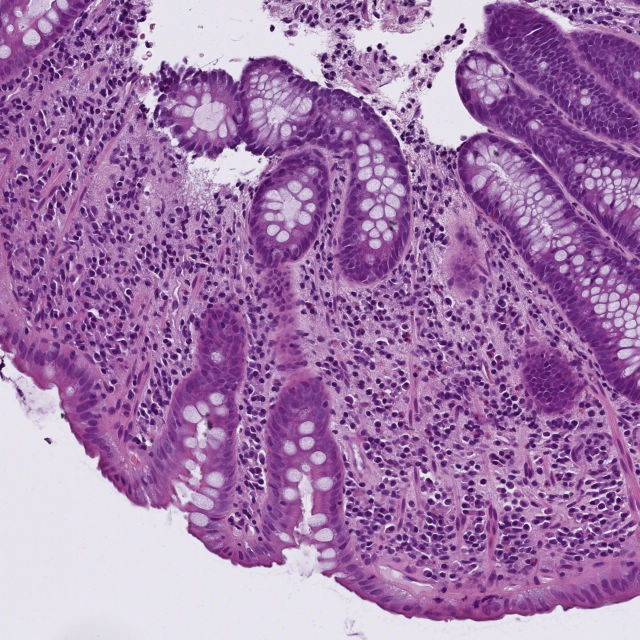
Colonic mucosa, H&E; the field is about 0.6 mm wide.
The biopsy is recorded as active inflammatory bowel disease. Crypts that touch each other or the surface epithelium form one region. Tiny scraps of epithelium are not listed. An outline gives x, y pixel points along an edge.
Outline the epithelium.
(0, 84) (49, 48) (97, 0) (2, 0)
(163, 80) (160, 122) (197, 158) (215, 161) (240, 145) (267, 157) (316, 145) (347, 165) (335, 257) (348, 282) (374, 284) (400, 262) (413, 230) (408, 165) (389, 127) (362, 99) (324, 88) (274, 56) (254, 59) (237, 79) (215, 69) (172, 71)
(494, 4) (483, 34) (492, 52) (465, 56) (456, 86) (476, 120) (531, 150) (477, 134) (459, 152) (461, 185) (510, 236) (608, 382) (639, 404) (639, 268) (577, 212) (543, 166) (639, 258) (639, 157) (575, 130) (517, 80) (595, 135) (633, 145) (639, 118) (628, 104) (639, 110) (639, 44) (606, 31) (566, 32) (528, 6)
(0, 246) (0, 346) (7, 358) (40, 388) (56, 389) (75, 437) (119, 492) (140, 507) (177, 508) (189, 533) (224, 560) (249, 569) (281, 563) (285, 550) (313, 548) (322, 573) (361, 599) (396, 615) (434, 621) (496, 621) (507, 615) (545, 614) (558, 606) (568, 611) (639, 597) (639, 557) (561, 582) (469, 599) (408, 592) (358, 561) (344, 516) (345, 470) (331, 431) (331, 395) (320, 379) (303, 373) (281, 392) (270, 415) (267, 497) (260, 523) (251, 534) (236, 534) (228, 515) (237, 482) (237, 395) (246, 362) (242, 319) (224, 306) (205, 314) (197, 330) (195, 367) (176, 391) (166, 425) (149, 444) (148, 454) (131, 465) (105, 423) (97, 372) (77, 352) (38, 334) (16, 313)
(310, 151) (293, 154) (256, 189) (248, 216) (260, 261) (260, 296) (275, 315) (279, 330) (275, 350) (282, 366) (291, 372) (307, 364) (307, 336) (293, 264) (317, 238) (331, 194) (326, 163)
(457, 223) (453, 228) (452, 243) (444, 262) (445, 282) (458, 296) (474, 298) (478, 296) (487, 281) (484, 274) (483, 253) (478, 239) (463, 223)
(529, 349) (520, 359) (521, 378) (538, 409) (554, 415) (573, 408) (581, 395) (582, 384) (567, 358) (548, 345)
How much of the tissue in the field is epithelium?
About 40%.